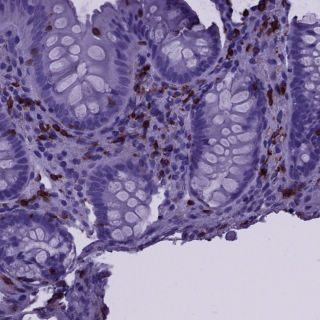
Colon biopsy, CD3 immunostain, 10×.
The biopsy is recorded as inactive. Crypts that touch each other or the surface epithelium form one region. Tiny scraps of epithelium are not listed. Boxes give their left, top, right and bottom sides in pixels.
Epithelium makes up about 50% of the tissue, in 6 regions, 4 cut by the border.
Epithelium:
left=0, top=105, right=32, bottom=200
left=0, top=0, right=220, bottom=132
left=187, top=66, right=266, bottom=210
left=287, top=18, right=319, bottom=180
left=0, top=212, right=76, bottom=285
left=87, top=158, right=157, bottom=248